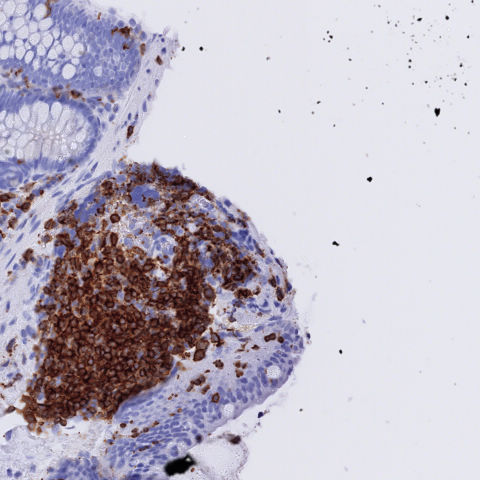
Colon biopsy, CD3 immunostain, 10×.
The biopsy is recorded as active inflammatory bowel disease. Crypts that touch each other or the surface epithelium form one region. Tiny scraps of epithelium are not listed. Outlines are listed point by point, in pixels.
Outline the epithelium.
(125, 21) (83, 0) (0, 0) (0, 71) (24, 85) (0, 86) (0, 190) (92, 159) (102, 122) (70, 93) (117, 101) (137, 83) (144, 51)
(300, 329) (278, 319) (228, 339) (214, 363) (177, 363) (158, 388) (129, 398) (115, 422) (127, 435) (116, 438) (108, 467) (80, 452) (60, 460) (46, 479) (171, 479) (195, 463) (195, 448) (294, 375) (306, 349)
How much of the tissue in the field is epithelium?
About 35%.